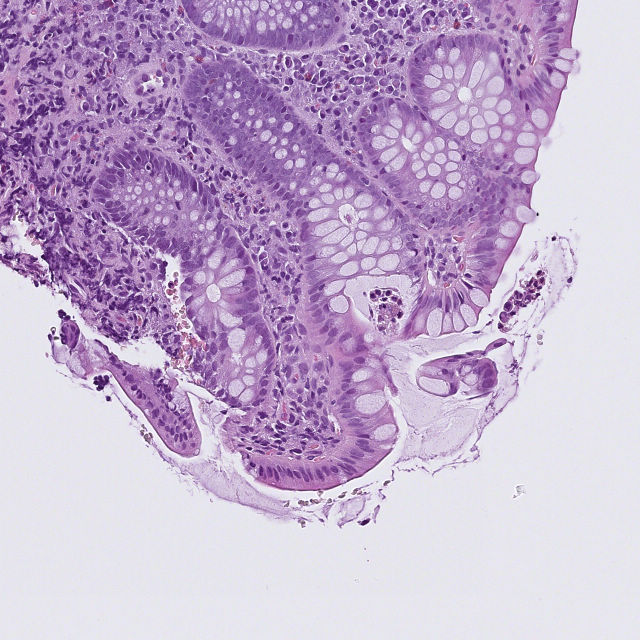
Colonic mucosa, H&E; the field is about 0.6 mm wide.
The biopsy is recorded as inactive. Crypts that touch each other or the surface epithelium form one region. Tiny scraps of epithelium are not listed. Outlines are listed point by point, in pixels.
Epithelium:
180,0 191,22 208,37 238,47 318,49 334,39 344,22 339,0
579,0 519,0 536,61 516,76 485,33 421,46 408,63 413,102 381,97 357,119 359,144 386,193 246,67 221,57 191,72 183,94 195,119 299,227 302,318 335,362 339,449 313,461 247,455 243,464 255,481 326,491 362,477 392,451 400,430 390,403 360,407 363,397 394,387 383,344 334,300 349,280 395,257 390,274 407,277 415,290 400,339 451,334 475,321 524,228 519,208 531,206 539,149 578,55; excluding 425,230 450,231 464,241 468,270 454,285 442,287 430,282 424,261
126,141 103,164 93,197 129,235 179,261 180,297 203,342 191,368 215,397 255,411 269,398 277,356 251,259 195,176 170,157
50,329 46,336 56,364 63,364 76,379 86,381 94,375 114,378 170,450 185,458 197,453 202,436 189,400 191,392 175,377 158,368 143,370 121,360 98,338 86,338 70,318 61,318 59,327
507,341 499,338 483,350 431,359 417,370 416,384 423,392 442,398 455,395 462,386 467,389 465,392 467,395 485,397 492,391 500,374 497,363 487,355 490,351 505,345
Epithelium makes up about 45% of the tissue, in 5 regions, 2 cut by the border.